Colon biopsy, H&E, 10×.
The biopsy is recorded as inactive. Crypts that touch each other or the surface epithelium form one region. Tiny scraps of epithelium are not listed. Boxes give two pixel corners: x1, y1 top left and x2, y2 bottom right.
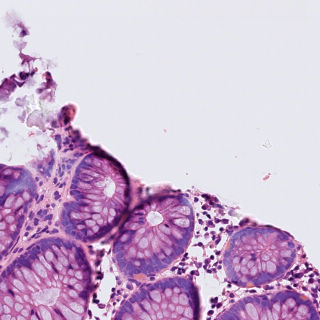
Epithelium makes up about 60% of the tissue, in 5 regions, 4 cut by the border.
Epithelium:
x1=0 y1=163 x2=39 y2=263
x1=0 y1=148 x2=196 y2=319
x1=222 y1=222 x2=297 y2=288
x1=112 y1=276 x2=204 y2=319
x1=215 y1=290 x2=319 y2=319